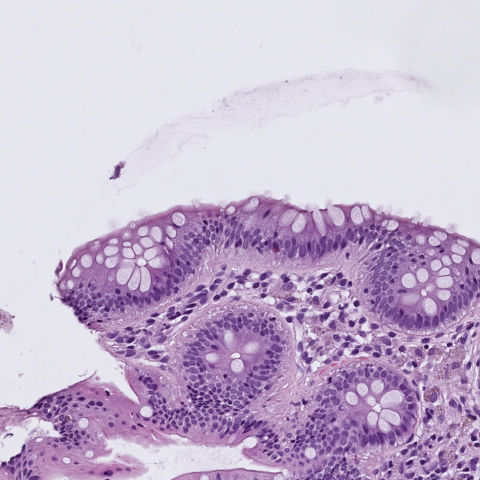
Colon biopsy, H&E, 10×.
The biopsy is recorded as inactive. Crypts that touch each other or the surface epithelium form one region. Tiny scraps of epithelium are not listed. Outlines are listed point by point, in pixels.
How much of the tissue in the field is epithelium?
About 70%.
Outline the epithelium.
57,283 63,303 104,332 179,295 205,268 232,261 284,271 346,265 357,273 374,320 424,334 479,308 479,243 368,203 309,210 255,195 226,205 178,205 75,251
418,395 398,371 364,358 345,360 327,380 303,387 292,375 289,326 264,303 232,303 182,327 163,366 128,366 125,379 135,400 86,380 42,398 37,417 58,434 30,437 0,466 0,479 133,478 144,471 134,458 98,460 112,450 107,441 161,445 172,437 208,448 240,445 242,456 264,467 172,479 371,479 373,459 414,431